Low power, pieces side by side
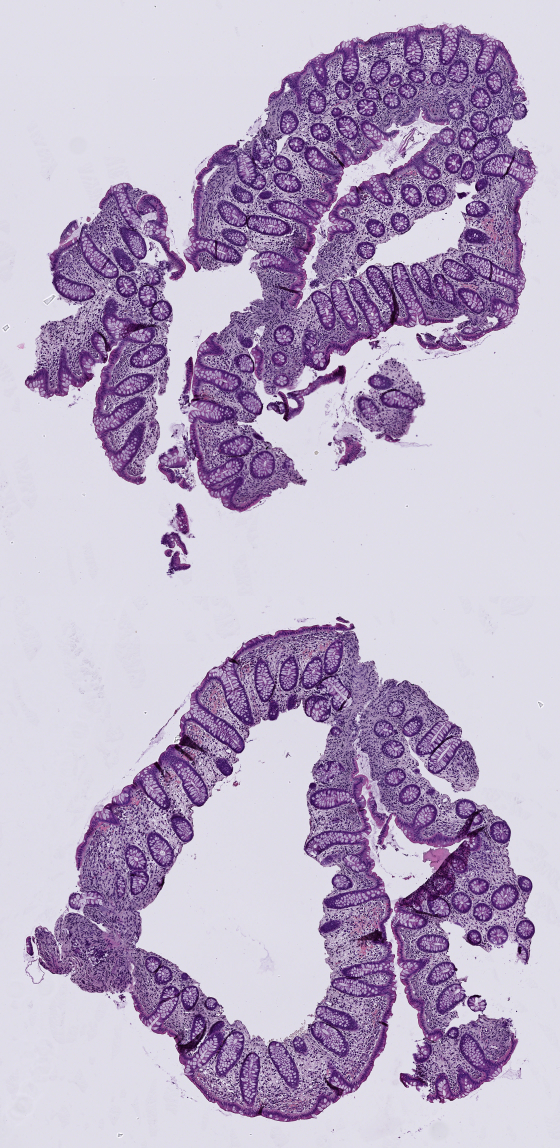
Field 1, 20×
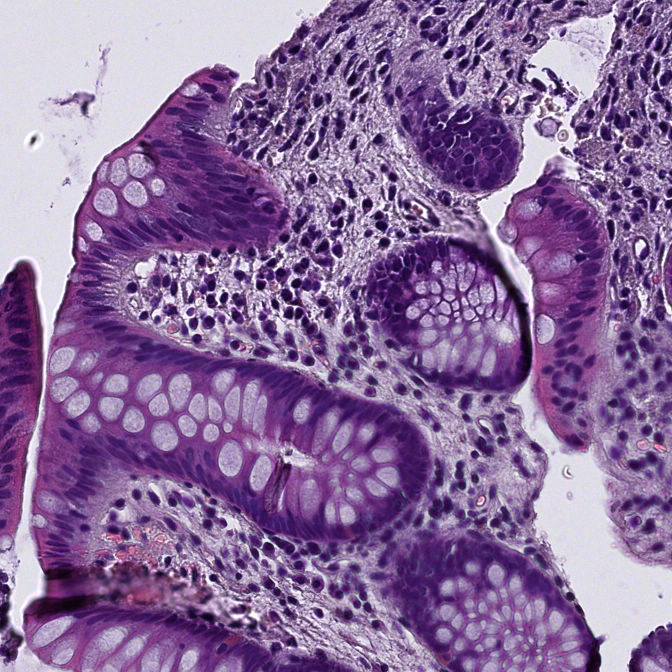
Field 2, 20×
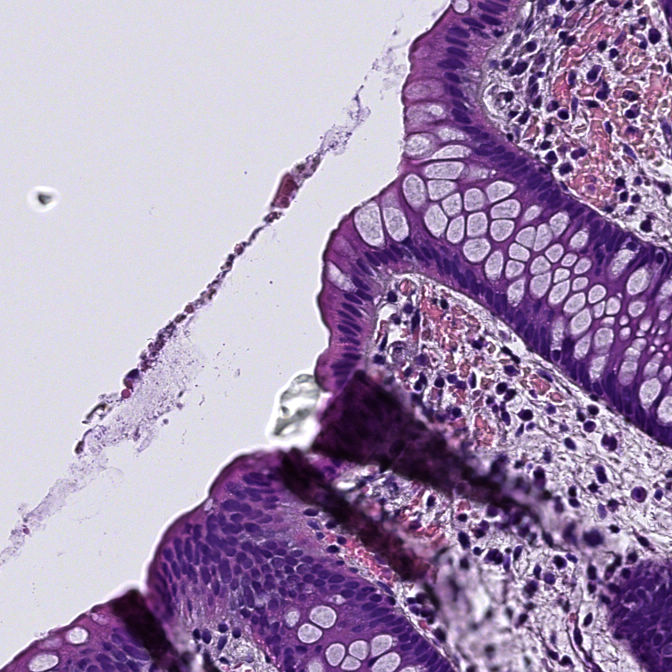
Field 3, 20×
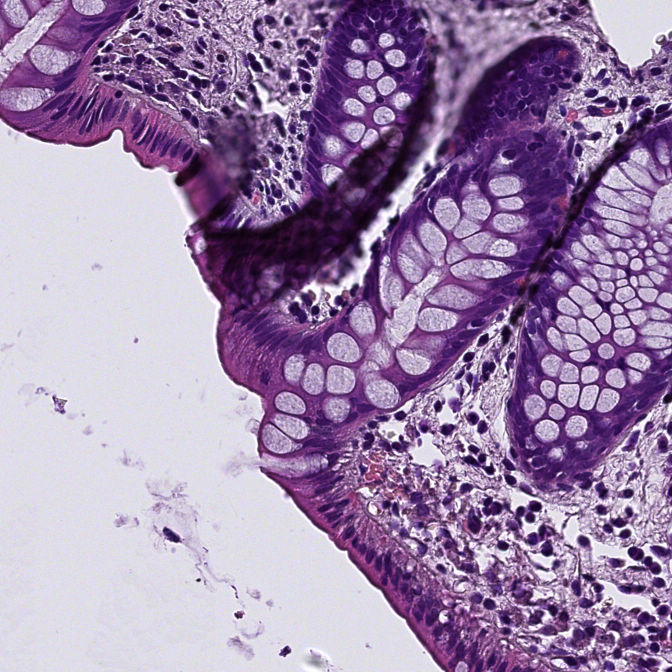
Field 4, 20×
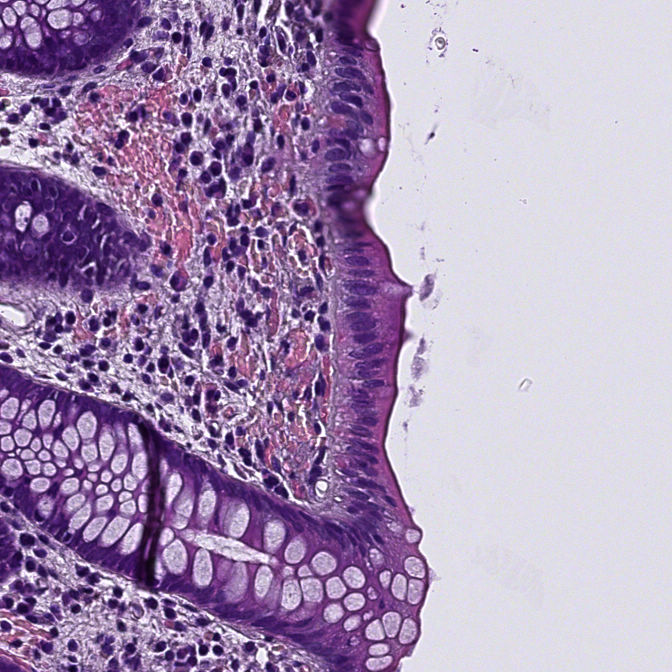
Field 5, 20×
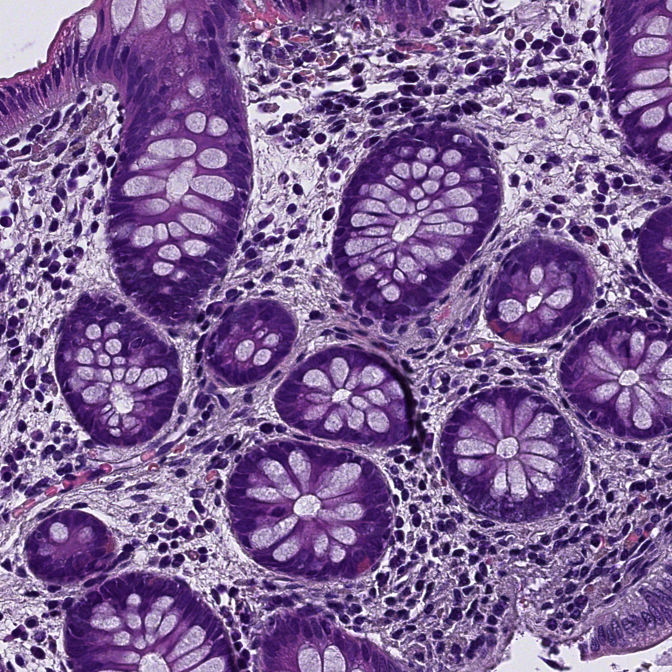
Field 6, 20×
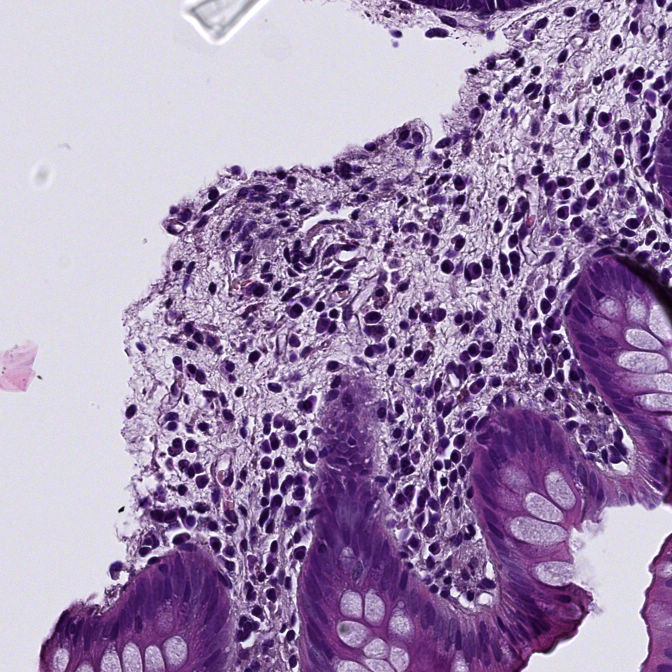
Colon biopsy, hematoxylin and eosin, low and high power.
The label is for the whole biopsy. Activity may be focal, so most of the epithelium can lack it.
Colonic mucosa without active inflammation.